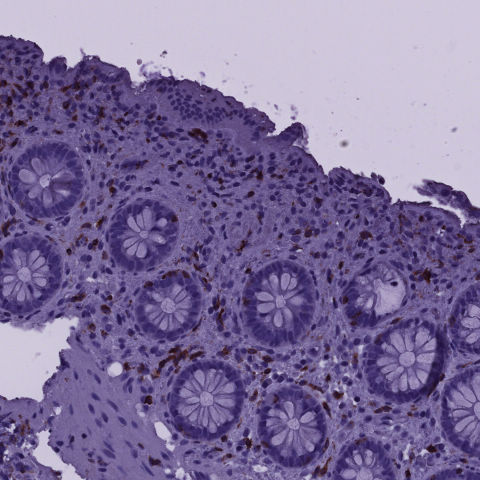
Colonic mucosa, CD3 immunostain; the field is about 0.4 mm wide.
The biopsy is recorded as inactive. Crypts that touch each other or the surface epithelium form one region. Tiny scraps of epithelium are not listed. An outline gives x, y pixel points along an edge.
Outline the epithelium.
40,69 43,75 70,80 80,68 90,66 101,82 121,81 125,84 127,105 131,106 143,97 152,96 159,103 167,121 185,127 229,128 234,133 236,143 244,150 258,153 267,148 276,149 286,163 310,180 330,186 345,186 356,175 354,171 341,165 326,171 304,148 295,147 294,143 304,138 304,127 300,123 277,133 277,125 267,113 255,107 247,107 236,97 195,79 178,78 172,72 167,75 152,73 137,86 127,69 97,54 85,53 73,66 67,64 65,57 58,56 44,63
40,236 18,236 0,249 0,306 16,315 42,307 62,283 63,256
64,142 34,143 12,164 8,179 11,195 17,207 30,216 62,216 83,196 85,165 77,152
155,198 145,198 122,208 109,227 110,253 116,263 127,271 144,273 156,268 177,248 180,239 178,217 168,205
416,188 419,193 461,211 468,220 479,222 479,207 463,192 431,180 424,180 423,186
184,270 170,270 143,284 134,313 150,337 174,340 196,323 203,298 196,281
205,360 187,366 178,375 168,408 177,430 194,440 212,441 227,434 240,419 245,388 235,368
288,260 277,260 259,270 243,292 244,326 255,341 272,347 297,343 316,311 310,276
403,262 380,257 350,277 340,297 343,313 350,323 372,329 407,307 410,278
420,316 405,317 385,329 366,350 364,374 374,395 395,403 419,401 441,379 448,362 448,343 435,324
456,374 444,387 440,424 451,445 479,458 479,366
478,282 469,286 458,296 449,316 448,325 456,345 466,353 479,356
285,386 273,391 258,409 257,433 276,462 287,468 302,468 323,451 328,424 310,393
331,474 331,479 396,479 391,457 380,443 370,438 360,438 346,445
427,479 479,479 479,475 475,472 459,468 447,468 433,474
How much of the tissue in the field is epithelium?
About 35%.